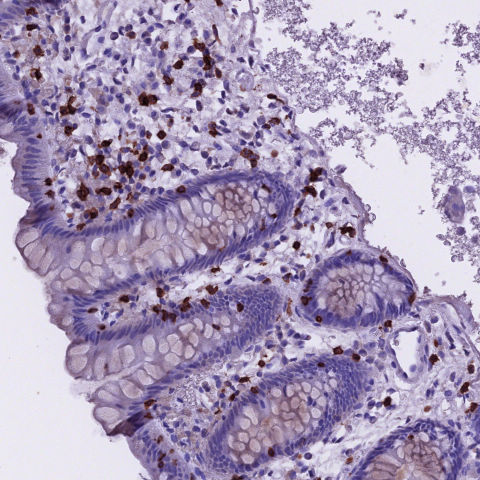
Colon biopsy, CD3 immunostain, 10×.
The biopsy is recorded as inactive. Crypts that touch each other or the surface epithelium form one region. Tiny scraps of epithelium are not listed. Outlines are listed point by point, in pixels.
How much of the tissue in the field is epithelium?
About 40%.
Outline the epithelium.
0,0 0,137 16,146 13,189 28,204 14,243 44,281 47,311 69,341 64,366 75,380 97,384 90,396 94,419 111,437 126,440 150,479 196,479 155,423 152,403 191,374 243,354 279,320 285,296 273,285 249,281 116,325 100,323 95,308 139,285 216,267 285,226 295,192 277,172 252,165 225,168 111,223 70,225 52,189 49,123 19,96 0,50 19,22 73,0
300,297 310,320 327,328 361,331 404,318 417,290 413,280 385,258 348,250 320,264
372,372 322,355 269,373 232,406 203,449 204,463 217,475 237,475 306,450 361,405
467,448 444,422 420,420 381,440 352,479 460,479